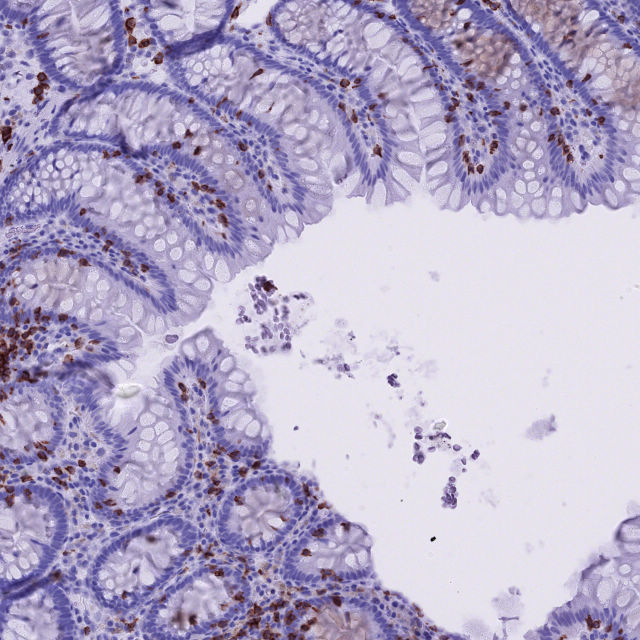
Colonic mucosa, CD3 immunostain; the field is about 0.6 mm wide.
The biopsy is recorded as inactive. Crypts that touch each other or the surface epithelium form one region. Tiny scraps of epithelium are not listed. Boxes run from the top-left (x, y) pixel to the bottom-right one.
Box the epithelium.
(0, 0) to (639, 526)
(0, 484) to (77, 639)
(217, 471) to (307, 556)
(89, 515) to (198, 615)
(142, 565) to (252, 639)
(283, 593) to (409, 639)
(283, 515) to (375, 585)
(524, 512) to (639, 639)
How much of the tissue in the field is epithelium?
About 75%.